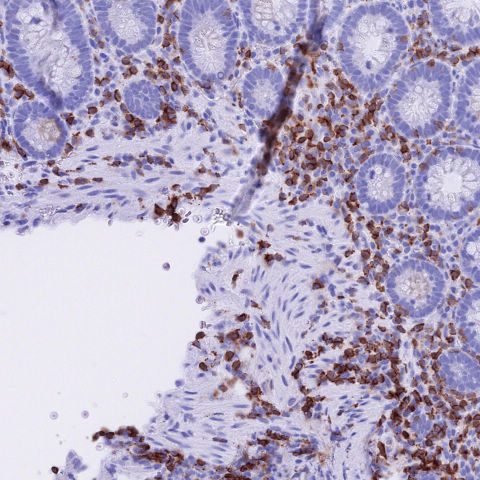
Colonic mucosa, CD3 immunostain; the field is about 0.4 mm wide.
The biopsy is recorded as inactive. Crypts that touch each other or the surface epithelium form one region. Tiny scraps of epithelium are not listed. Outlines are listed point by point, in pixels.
Epithelium makes up about 25% of the tissue, in 17 regions, 10 cut by the border.
Epithelium:
9,0 7,55 18,77 43,99 16,110 13,132 28,155 52,159 68,140 58,113 74,111 92,90 92,51 73,0
92,0 101,32 129,56 144,50 154,41 157,18 153,0
135,81 123,92 123,102 139,117 152,119 159,115 163,106 164,95 160,89 146,81
187,0 179,14 180,54 193,77 207,86 219,86 237,68 237,15 226,0
238,6 258,43 281,45 296,36 308,12 318,26 325,26 344,11 347,0 238,0
258,67 243,81 241,101 257,117 279,124 292,114 294,91 282,71 273,66
384,3 361,5 346,19 338,34 336,49 341,67 353,85 363,92 381,89 388,82 409,44 409,29 402,16; excluding 369,34 381,37 381,45 379,50 384,55 385,60 383,62 373,64 365,57 362,49 359,47 359,45 368,38
443,64 429,62 406,69 395,82 387,100 387,112 406,138 433,136 449,121 452,76
429,0 432,26 442,37 461,46 471,46 479,41 477,6 473,5 469,9 464,6 448,9 449,3 464,0
478,62 466,71 458,86 455,118 461,127 479,138
388,154 365,160 358,171 358,195 366,210 372,214 386,214 396,209 404,195 406,172 397,159
479,151 448,147 435,151 421,164 414,193 416,204 431,219 461,221 479,207
479,227 473,231 468,237 464,239 460,250 460,260 464,272 479,283
411,258 396,265 386,276 386,291 399,313 412,320 420,320 432,314 443,302 447,283 433,264
437,362 435,375 437,381 445,388 458,393 472,392 479,388 479,360 473,355 461,350 453,350
479,290 465,295 456,311 456,325 460,338 466,346 479,354 479,319 476,317 479,313
422,409 415,411 407,421 408,432 415,439 421,439 428,432 432,424 430,415